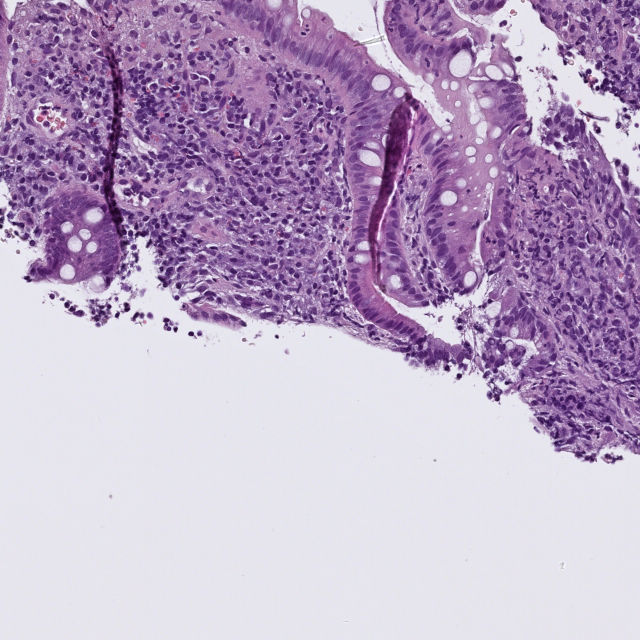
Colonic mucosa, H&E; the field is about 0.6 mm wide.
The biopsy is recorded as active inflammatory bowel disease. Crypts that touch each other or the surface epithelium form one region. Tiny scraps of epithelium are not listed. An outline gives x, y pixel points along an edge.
Epithelium makes up about 35% of the tissue, in 9 regions, 6 cut by the border.
Epithelium:
2,0 0,0 0,118 3,111 3,105 6,95 6,85 8,78 8,66 10,57 6,45 6,30 8,15
86,0 93,10 106,15 121,14 140,7 150,0
191,0 256,44 321,75 346,101 346,161 354,197 346,254 350,299 397,340 403,353 428,367 469,358 467,348 436,338 390,302 408,308 427,304 408,265 404,212 394,186 405,153 416,152 431,177 424,232 454,292 469,295 502,271 520,211 520,187 539,174 543,156 531,137 528,101 516,59 504,45 507,37 488,36 461,19 447,0 385,3 383,28 392,50 452,116 441,125 401,76 379,65 363,44 317,9 301,8 297,0
456,0 459,4 459,7 463,12 478,17 485,17 493,14 500,10 508,1 508,0
531,0 534,9 540,15 542,21 553,31 559,32 561,28 562,12 558,1
555,102 542,120 541,141 561,152 576,152 567,162 568,169 592,189 639,276 639,200 634,195 623,196 604,148 570,105
65,190 53,202 44,255 30,266 30,273 41,282 78,284 101,293 113,282 122,257 118,213 84,189
184,309 189,317 195,321 205,321 233,330 238,330 247,326 247,323 243,319 227,311 221,310 214,305 190,302
511,285 505,293 496,294 500,308 483,354 489,365 510,363 519,371 521,380 530,382 548,370 558,350 548,322